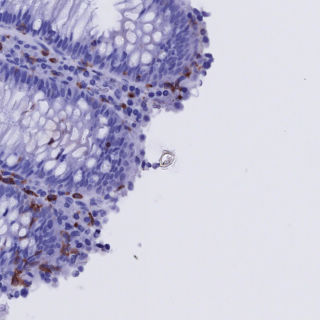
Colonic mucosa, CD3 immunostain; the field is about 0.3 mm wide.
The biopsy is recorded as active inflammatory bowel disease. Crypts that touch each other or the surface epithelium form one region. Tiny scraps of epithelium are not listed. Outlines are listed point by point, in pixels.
Epithelium makes up about 65% of the tissue, in 3 regions, 3 cut by the border.
Epithelium:
0,59 0,168 68,192 107,197 139,169 136,131 86,92
0,0 2,25 88,67 162,87 197,66 198,24 175,0 121,0 118,27 106,31 88,0
0,183 0,269 48,267 68,244 45,205